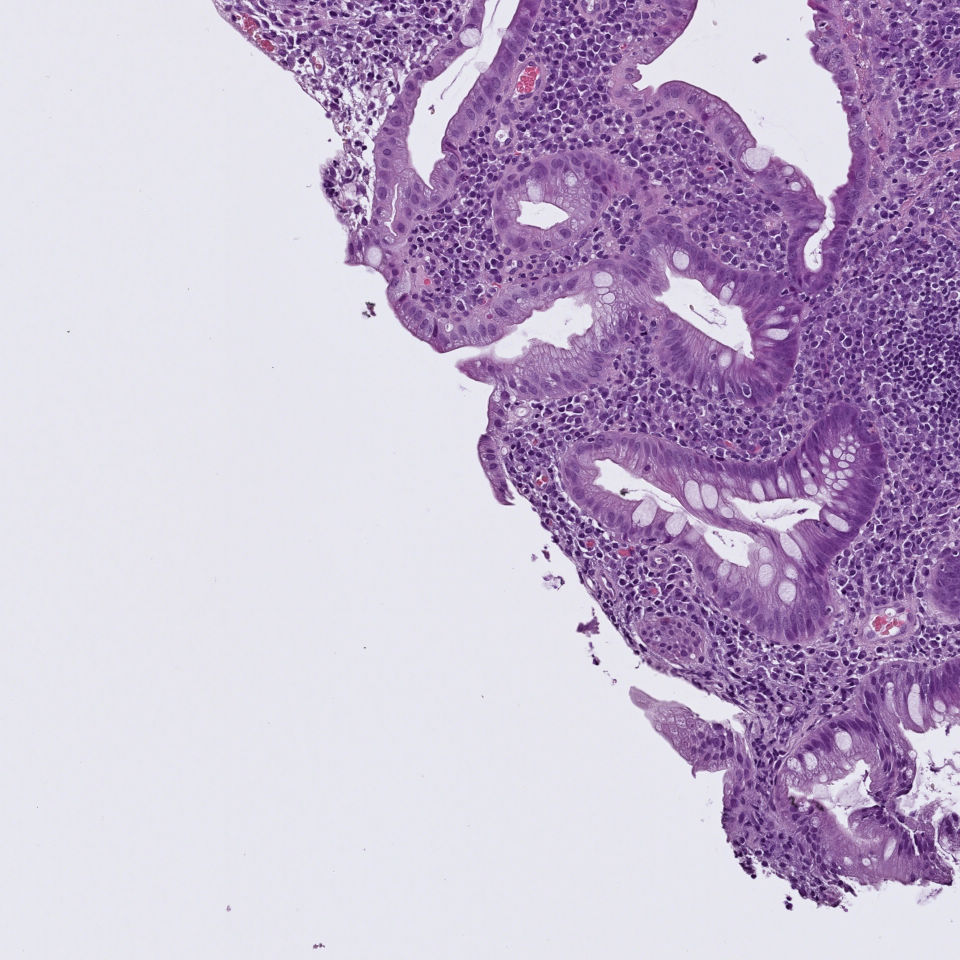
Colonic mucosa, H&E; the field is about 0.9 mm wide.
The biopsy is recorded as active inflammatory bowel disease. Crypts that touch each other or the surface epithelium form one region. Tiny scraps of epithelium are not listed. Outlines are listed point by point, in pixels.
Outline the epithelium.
842,0 808,0 814,21 809,34 811,53 831,74 841,94 851,150 847,181 831,198 832,226 819,241 820,264 815,269 806,262 805,247 822,229 827,209 810,180 778,157 754,167 747,154 757,148 756,139 739,114 717,96 683,81 657,88 635,85 641,79 638,66 651,63 676,41 693,19 699,0 655,0 664,8 664,19 620,61 614,78 613,97 620,108 637,118 672,109 692,113 740,170 782,208 791,232 785,276 724,265 669,219 660,218 647,224 626,253 584,264 569,279 510,287 470,317 442,319 430,314 407,290 400,245 414,217 447,195 461,165 464,139 510,82 542,0 519,0 491,64 450,120 441,142 443,156 427,182 413,166 408,147 422,88 476,46 470,37 483,33 489,0 473,0 464,20 453,28 450,41 435,49 407,78 374,138 371,216 348,234 343,263 377,272 386,283 386,297 402,326 443,354 496,344 535,311 551,307 558,299 582,297 593,310 602,312 583,333 573,335 566,348 540,342 512,359 482,355 464,364 471,378 493,387 477,451 502,503 510,504 502,465 509,408 523,400 555,399 602,380 615,353 647,323 654,328 661,367 708,398 762,406 788,385 806,321 801,296 818,293 834,282 848,234 870,197 871,153 856,76 842,38; excluding 669,277 696,280 723,305 738,307 750,333 749,354 708,336 657,300 667,290
645,175 597,153 549,156 497,187 495,225 506,243 521,253 553,251 567,241 586,239 603,209 621,194 641,190 647,184; excluding 518,221 522,212 521,202 550,204 568,215 566,220 557,222 548,228 523,224
887,463 859,410 838,405 792,454 763,463 603,433 567,455 563,483 621,537 682,552 719,604 760,634 802,644 826,634 836,614 831,565 871,516; excluding 733,500 737,498 749,503 758,504 783,499 794,501 802,499 818,505 819,511 816,518 800,521 786,533 787,537 797,549 796,553 792,553 787,549 778,532 769,527 751,522 738,510; excluding 596,462 609,460 632,476 644,480 674,498 691,516 726,530 737,530 752,537 757,546 748,553 748,564 741,565 723,558 708,543 703,533 688,521 678,530 672,530 671,521 675,514 663,508 656,501 653,503 652,516 648,521 638,518 637,513 643,505 643,501 623,498 597,483 596,480 601,476 601,469
638,625 638,634 651,651 675,664 691,661 703,643 699,630 681,618 647,619
958,549 947,550 936,566 930,583 929,595 933,604 943,614 959,621
632,687 629,692 632,701 646,712 656,733 693,770 723,772 721,819 725,824 735,822 742,813 747,786 753,780 752,762 740,735 719,722 700,718 682,704 659,701
959,657 934,668 884,665 860,685 848,712 820,724 786,758 771,795 800,861 827,878 864,884 947,880 939,849 946,840 958,851 959,814 912,836 887,812 896,810 918,771 904,732 959,726; excluding 862,761 872,774 869,794 875,804 853,811 849,815 847,826 844,827 822,800 814,795 814,791 845,778 854,771 856,764
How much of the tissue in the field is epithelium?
About 40%.